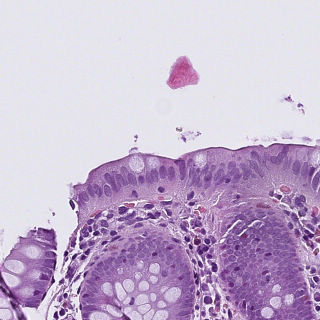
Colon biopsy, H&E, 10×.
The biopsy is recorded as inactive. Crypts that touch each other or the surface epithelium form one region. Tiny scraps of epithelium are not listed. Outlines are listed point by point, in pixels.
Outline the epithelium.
54,231 32,231 0,262 0,319 27,319 22,309 40,306 57,267
317,319 299,243 270,192 286,183 319,204 318,145 211,147 178,158 135,151 73,186 80,225 107,205 163,191 212,200 223,239 219,276 247,319
176,239 146,227 112,246 84,279 82,319 193,319 195,280
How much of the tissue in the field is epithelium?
About 65%.